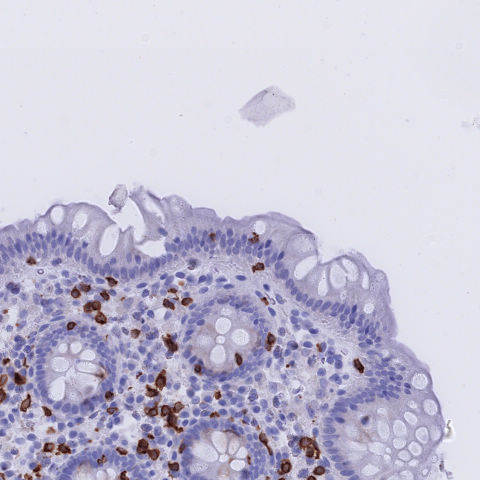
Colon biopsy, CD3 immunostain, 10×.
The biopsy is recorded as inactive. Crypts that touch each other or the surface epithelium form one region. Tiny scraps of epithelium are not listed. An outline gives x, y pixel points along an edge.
Epithelium:
(0, 226) (0, 287) (26, 270) (61, 266) (120, 285) (185, 265) (216, 264) (267, 275) (354, 354) (356, 378) (320, 427) (323, 451) (339, 477) (427, 479) (447, 437) (443, 406) (429, 366) (397, 339) (387, 274) (362, 255) (343, 253) (323, 261) (317, 236) (277, 211) (221, 217) (177, 195) (151, 191) (147, 196) (156, 210) (133, 200) (144, 225) (139, 239) (133, 226) (123, 229) (86, 201) (58, 201) (34, 218)
(67, 319) (48, 330) (37, 344) (36, 394) (60, 413) (85, 415) (111, 397) (117, 382) (118, 353) (95, 326)
(220, 292) (204, 299) (185, 322) (181, 355) (203, 377) (236, 381) (264, 365) (274, 344) (273, 323) (251, 294)
(57, 479) (148, 479) (143, 466) (120, 449) (101, 447) (72, 458)
(183, 436) (181, 467) (188, 479) (258, 479) (266, 471) (268, 452) (263, 440) (228, 419) (205, 419)
Epithelium makes up about 55% of the tissue, in 5 regions, 3 cut by the border.